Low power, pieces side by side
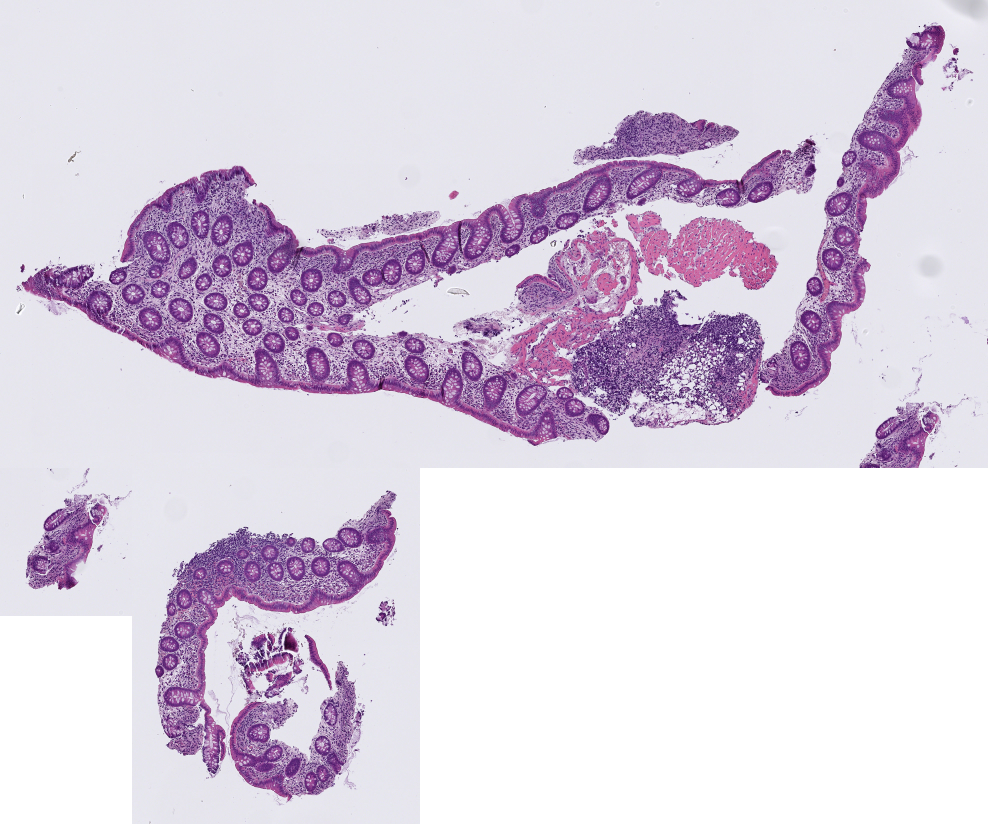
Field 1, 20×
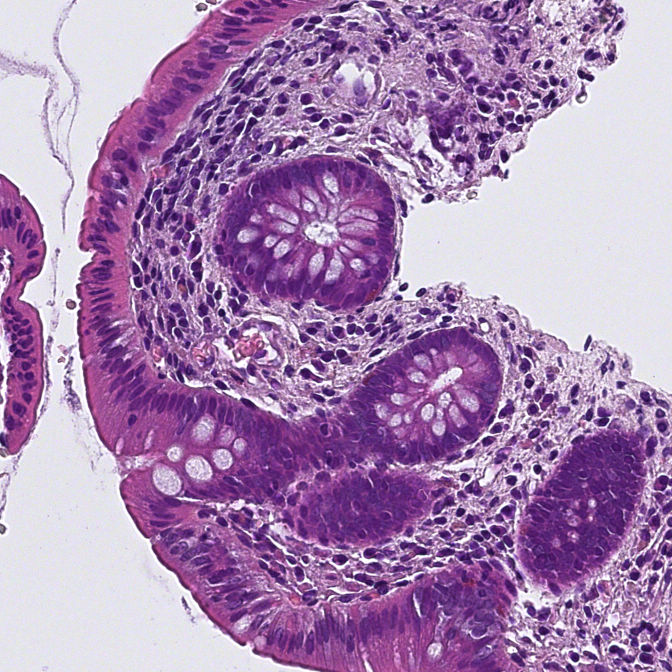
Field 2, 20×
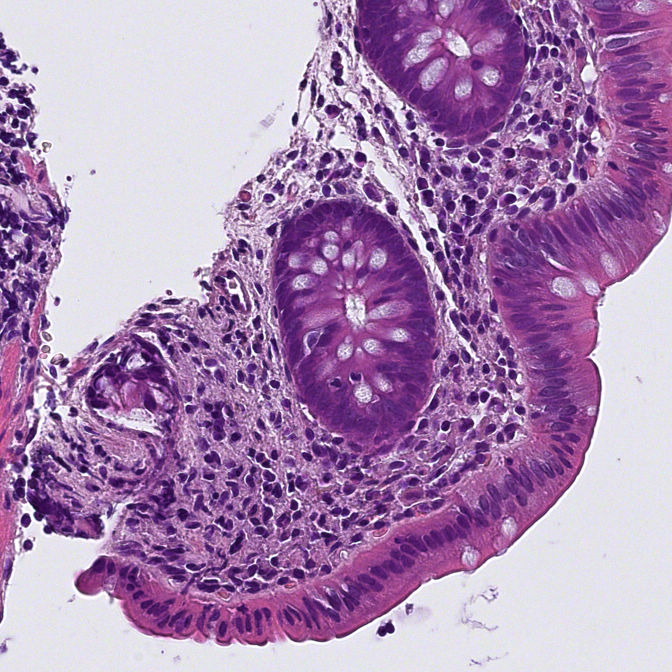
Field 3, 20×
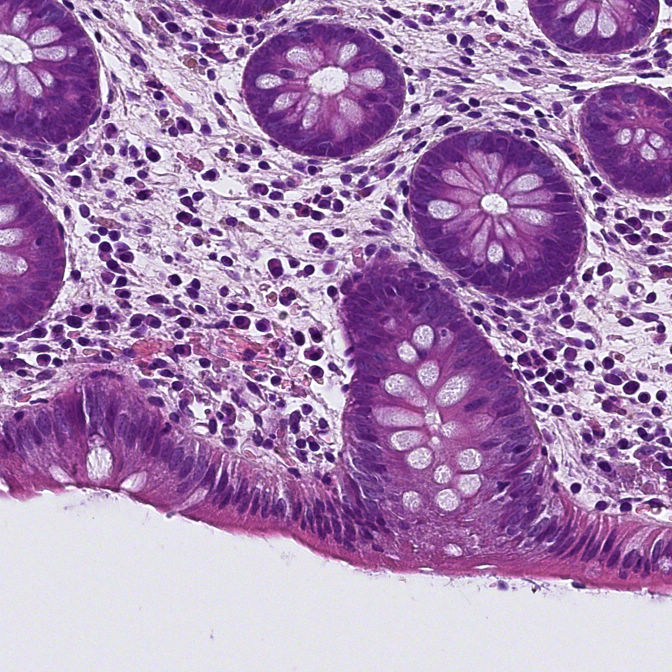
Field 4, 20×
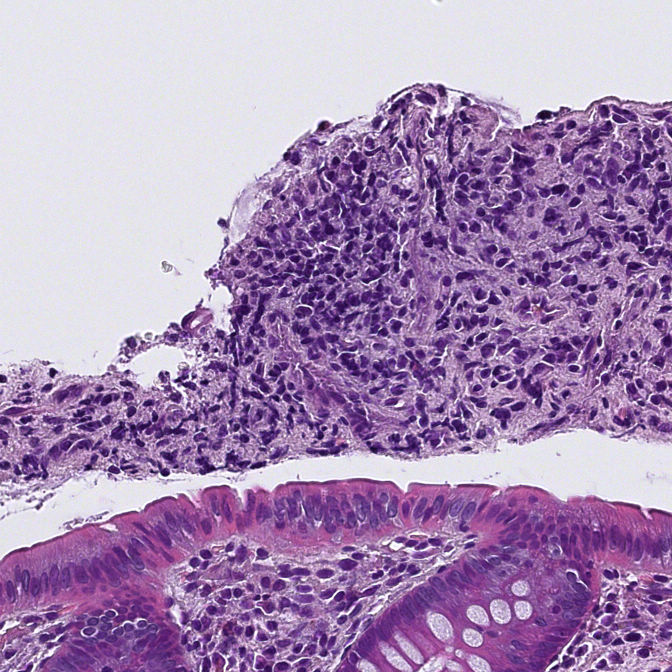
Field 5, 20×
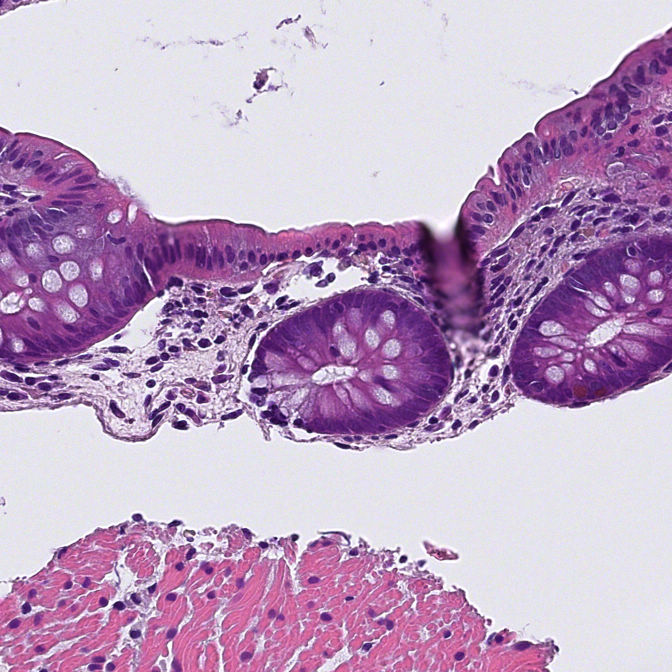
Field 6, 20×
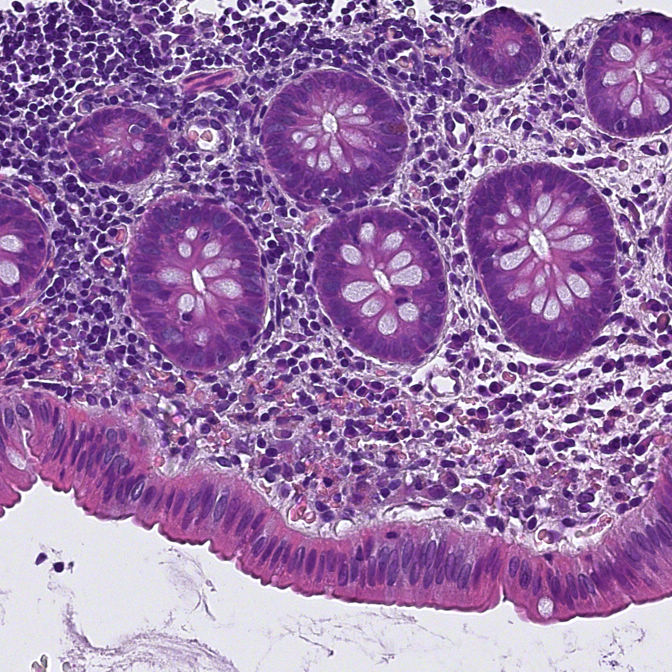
Colon biopsy, hematoxylin and eosin, low and high power.
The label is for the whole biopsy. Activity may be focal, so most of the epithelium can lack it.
Inactive: the epithelium is free of neutrophils.